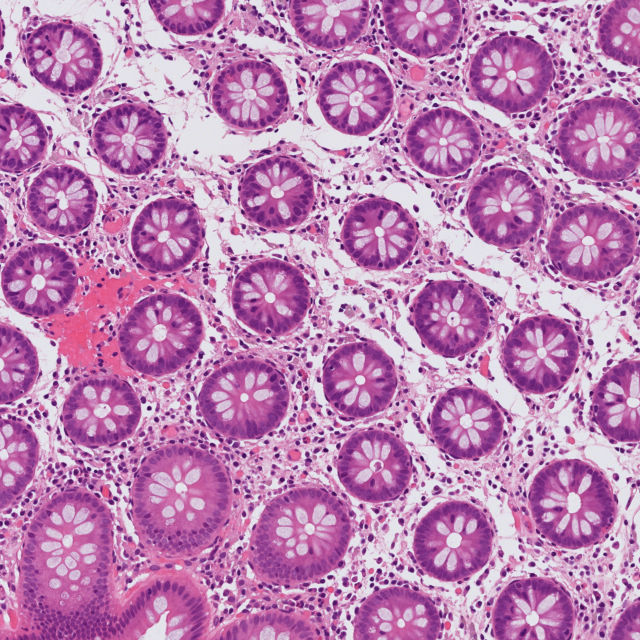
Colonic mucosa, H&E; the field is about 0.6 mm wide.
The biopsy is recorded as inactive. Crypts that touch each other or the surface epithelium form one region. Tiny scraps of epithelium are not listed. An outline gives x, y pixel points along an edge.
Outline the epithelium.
(0, 105) (0, 169) (18, 173) (44, 157) (49, 136) (39, 116) (21, 104)
(45, 24) (27, 39) (24, 47) (30, 72) (43, 86) (55, 92) (77, 95) (88, 90) (98, 81) (103, 68) (103, 54) (98, 43) (86, 30) (67, 21)
(126, 103) (100, 117) (93, 132) (94, 150) (114, 172) (136, 176) (151, 171) (164, 157) (168, 134) (155, 112) (140, 104)
(147, 0) (158, 22) (168, 31) (183, 37) (201, 35) (214, 29) (226, 8) (224, 0)
(214, 79) (212, 103) (230, 126) (243, 131) (265, 127) (276, 129) (284, 119) (291, 99) (286, 82) (275, 65) (242, 60) (228, 66)
(289, 18) (306, 44) (319, 50) (339, 50) (365, 31) (371, 7) (369, 0) (292, 0)
(345, 61) (325, 77) (317, 103) (333, 128) (358, 137) (374, 131) (385, 121) (392, 110) (395, 93) (386, 73) (375, 64)
(383, 2) (385, 27) (391, 40) (410, 55) (421, 59) (437, 56) (448, 49) (460, 31) (462, 10) (457, 0)
(442, 107) (422, 114) (410, 126) (406, 144) (419, 168) (447, 178) (464, 171) (477, 159) (482, 139) (469, 117)
(501, 36) (486, 43) (473, 57) (469, 79) (479, 100) (515, 114) (541, 100) (554, 70) (546, 50) (535, 41)
(586, 100) (561, 123) (559, 153) (567, 166) (589, 179) (624, 179) (639, 166) (639, 111) (622, 98)
(616, 0) (600, 20) (598, 42) (607, 56) (624, 65) (639, 67) (639, 0)
(23, 247) (2, 273) (5, 299) (26, 316) (62, 316) (79, 288) (79, 272) (72, 258) (46, 243)
(52, 166) (29, 189) (28, 211) (40, 229) (65, 237) (92, 223) (98, 194) (83, 171) (70, 165)
(188, 202) (176, 198) (159, 199) (150, 203) (137, 218) (131, 233) (132, 249) (149, 270) (172, 273) (185, 267) (199, 254) (204, 242) (204, 225) (200, 214)
(274, 155) (248, 171) (242, 182) (240, 201) (251, 220) (282, 231) (307, 218) (316, 196) (314, 179) (300, 163) (287, 156)
(376, 197) (352, 209) (342, 237) (345, 249) (358, 265) (383, 272) (397, 268) (410, 257) (418, 232) (413, 218) (399, 204)
(491, 171) (473, 186) (467, 214) (472, 228) (482, 240) (497, 247) (512, 248) (523, 244) (537, 231) (544, 216) (545, 198) (526, 173) (518, 169)
(599, 203) (570, 209) (553, 226) (548, 252) (554, 265) (567, 277) (580, 282) (594, 283) (614, 277) (631, 262) (636, 248) (630, 223) (616, 210)
(0, 324) (0, 405) (4, 405) (28, 393) (36, 381) (40, 366) (37, 351) (30, 340) (19, 330)
(117, 376) (84, 379) (67, 396) (62, 421) (67, 434) (88, 447) (109, 447) (134, 432) (141, 405) (132, 387)
(186, 298) (167, 293) (149, 296) (127, 315) (118, 328) (118, 345) (128, 365) (148, 376) (162, 376) (192, 359) (205, 327) (199, 311)
(242, 359) (216, 370) (206, 380) (199, 394) (199, 405) (212, 428) (236, 439) (252, 440) (276, 430) (287, 413) (291, 396) (286, 380) (275, 368) (258, 359)
(254, 262) (238, 275) (228, 300) (236, 316) (259, 334) (277, 337) (301, 323) (311, 295) (306, 279) (295, 267) (277, 259)
(370, 342) (344, 346) (323, 369) (327, 399) (335, 409) (355, 419) (382, 411) (398, 382) (391, 358)
(433, 282) (412, 306) (413, 322) (423, 342) (447, 358) (479, 347) (491, 323) (490, 310) (481, 295) (463, 282)
(552, 315) (525, 320) (511, 332) (501, 351) (505, 370) (521, 389) (531, 394) (541, 395) (563, 387) (579, 356) (580, 346) (573, 331)
(638, 360) (625, 360) (613, 368) (593, 394) (593, 414) (601, 430) (624, 443) (639, 441)
(0, 622) (0, 639) (140, 639) (162, 616) (170, 639) (320, 639) (303, 617) (277, 611) (212, 632) (205, 594) (181, 574) (147, 578) (120, 598) (112, 514) (76, 488) (54, 496) (28, 528) (16, 606)
(12, 419) (0, 420) (0, 510) (18, 499) (33, 479) (40, 459) (36, 435)
(172, 444) (156, 450) (135, 478) (132, 506) (136, 533) (149, 551) (178, 559) (195, 556) (213, 543) (228, 521) (233, 492) (215, 456)
(319, 487) (288, 491) (261, 514) (249, 557) (264, 579) (290, 586) (311, 582) (343, 558) (354, 531) (347, 509)
(357, 432) (339, 455) (340, 480) (350, 493) (366, 502) (396, 498) (410, 480) (413, 465) (409, 452) (389, 432)
(464, 501) (437, 506) (421, 520) (415, 531) (413, 548) (419, 564) (429, 575) (444, 582) (462, 580) (478, 572) (487, 563) (493, 549) (494, 534) (485, 515)
(450, 389) (438, 400) (430, 420) (436, 442) (442, 450) (460, 460) (490, 454) (504, 431) (504, 420) (496, 402) (472, 387)
(557, 460) (534, 479) (530, 508) (547, 538) (560, 546) (584, 549) (612, 527) (618, 514) (606, 476) (585, 460)
(354, 621) (354, 639) (437, 639) (441, 628) (431, 599) (406, 587) (373, 594)
(498, 598) (492, 617) (496, 639) (570, 639) (576, 614) (571, 599) (553, 582) (538, 577) (513, 581)
(639, 602) (623, 613) (614, 626) (610, 639) (639, 639)
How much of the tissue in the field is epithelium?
About 50%.